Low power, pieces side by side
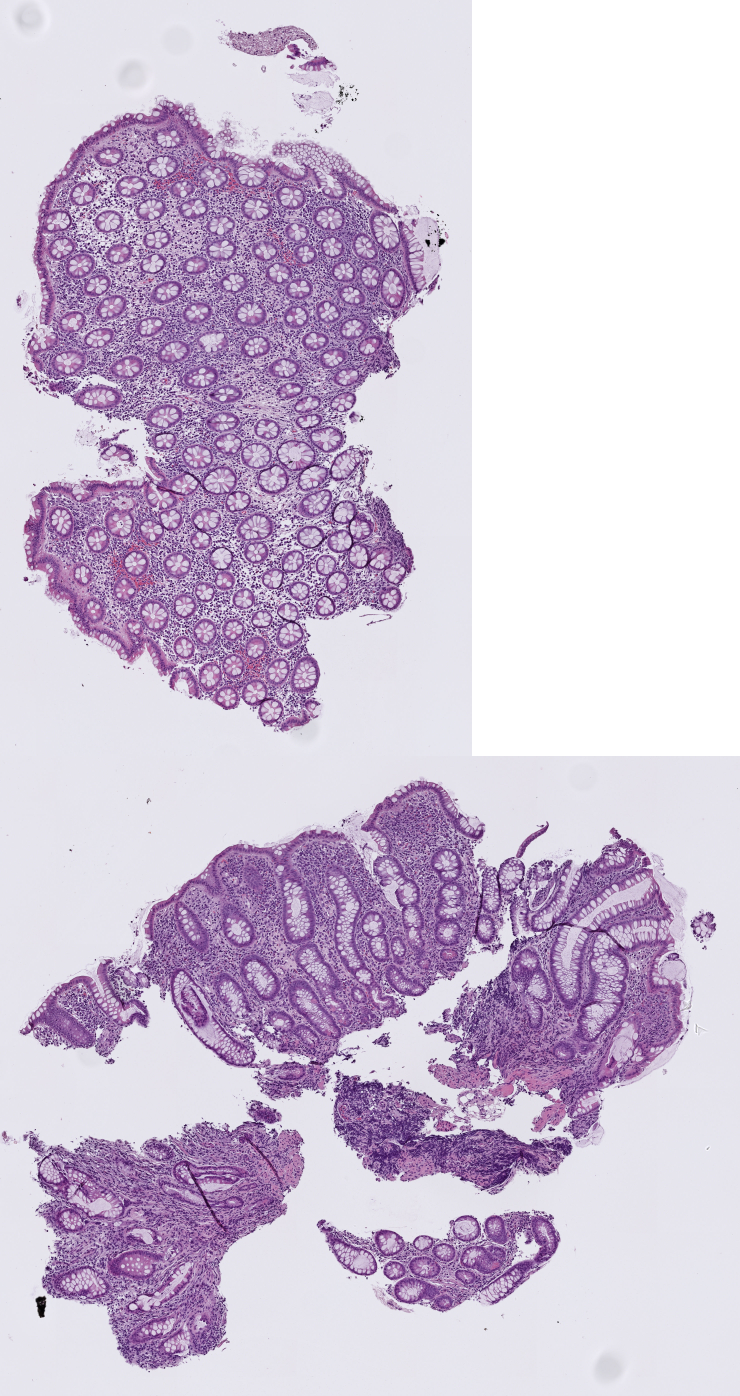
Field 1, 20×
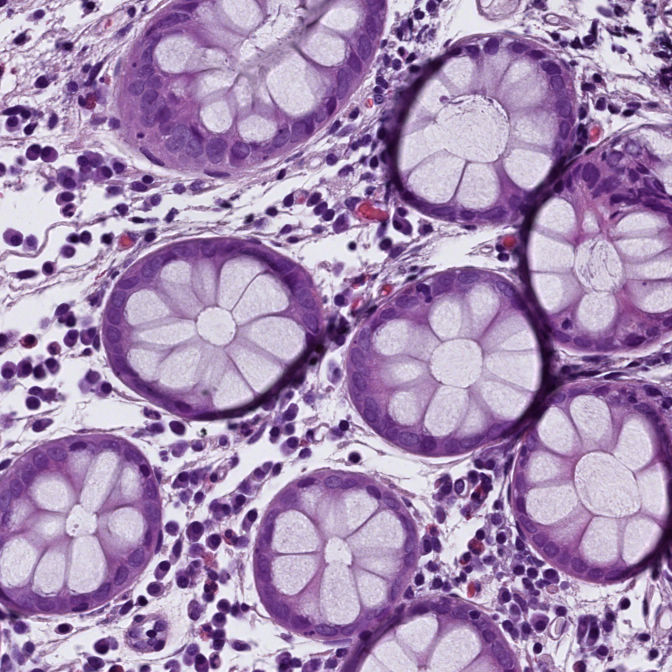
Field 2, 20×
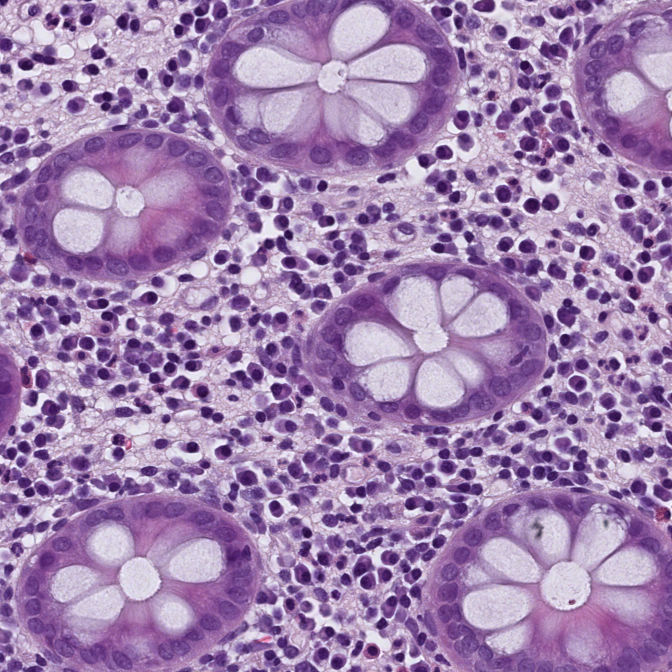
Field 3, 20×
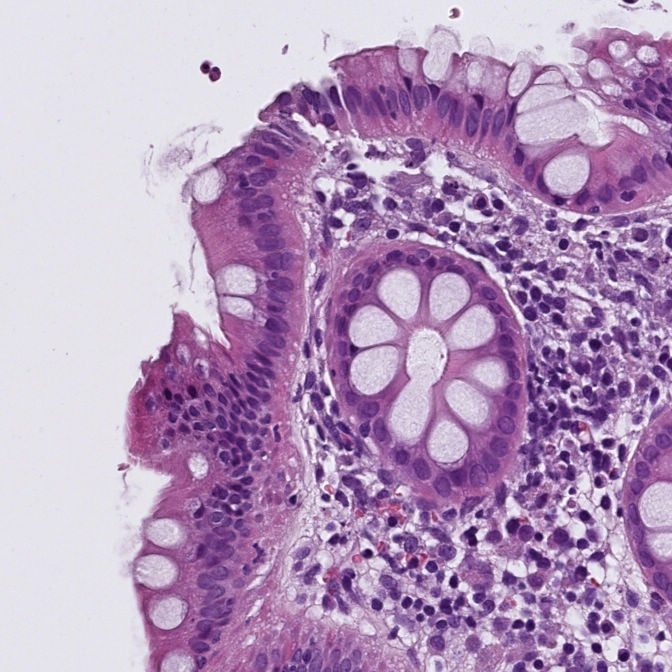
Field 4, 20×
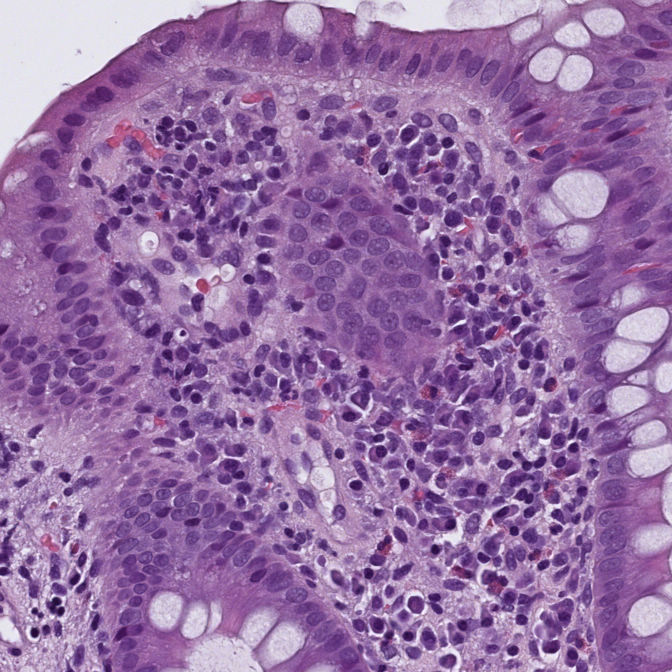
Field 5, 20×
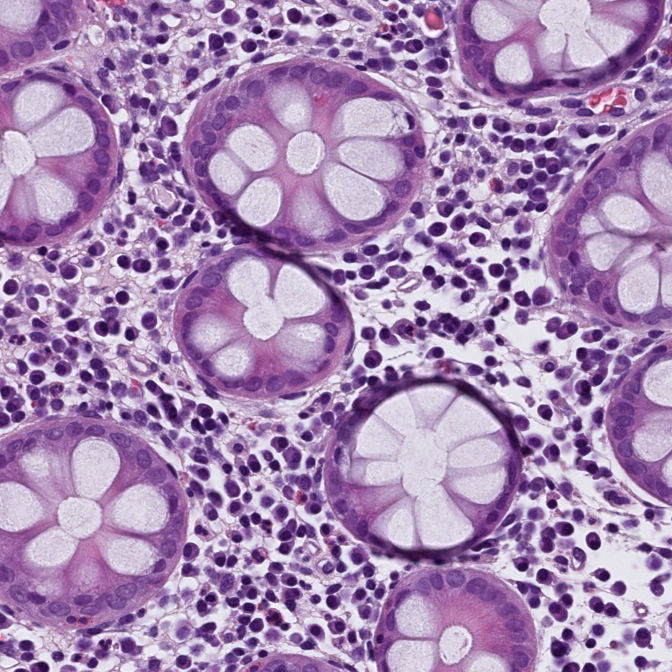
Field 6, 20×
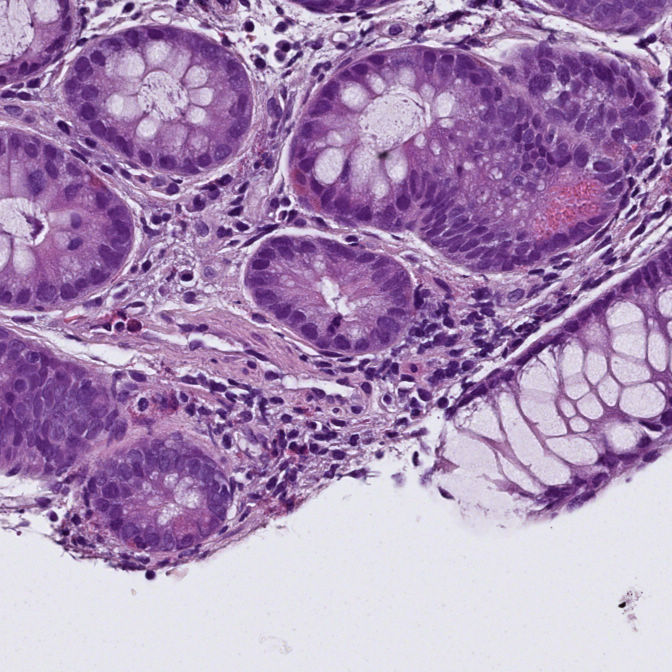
Endoscopic colon biopsy, H&E.
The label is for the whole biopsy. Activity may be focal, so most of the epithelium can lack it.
Colonic mucosa with active inflammation (intraepithelial neutrophils), in inflammatory bowel disease.